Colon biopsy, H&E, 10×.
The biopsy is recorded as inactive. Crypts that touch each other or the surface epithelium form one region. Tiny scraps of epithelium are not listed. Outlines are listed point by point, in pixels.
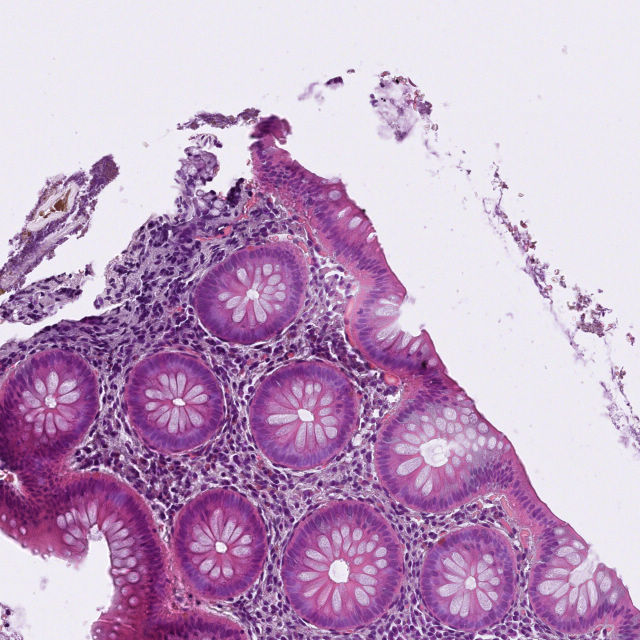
Epithelium makes up about 50% of the tissue, in 8 regions, 2 cut by the border.
Epithelium:
264,119 251,146 256,178 264,191 306,219 330,255 356,279 359,291 348,320 351,338 366,359 405,383 375,446 375,468 387,490 409,507 436,514 479,496 504,498 520,528 534,538 528,592 536,614 563,634 610,626 612,639 639,639 639,609 616,572 600,563 590,577 573,582 573,573 590,552 587,542 539,497 510,440 448,374 428,333 414,336 395,327 407,292 389,266 371,220 342,182 314,174 281,147 292,130 286,120 275,115; excluding 420,446 433,439 444,439 448,442 456,442 460,449 458,451 451,449 446,463 441,466 434,466 425,461
294,246 269,242 244,248 212,269 195,293 195,307 205,327 225,341 251,345 271,339 291,323 303,304 307,267
14,371 0,392 0,458 25,495 0,482 0,529 27,548 72,561 87,553 94,533 106,540 114,596 94,639 247,639 226,617 170,609 166,554 151,513 126,484 104,472 65,473 100,406 87,363 52,350
163,353 137,366 127,384 125,403 130,421 142,438 161,451 175,453 213,436 222,425 224,395 217,379 196,358
317,361 276,371 262,382 250,406 259,448 273,462 297,471 329,462 345,446 359,417 348,378
213,489 193,500 179,516 173,550 185,584 205,598 221,601 254,583 265,563 268,544 254,506 234,491
356,501 335,501 312,514 296,531 281,571 294,610 332,631 382,615 405,572 402,548 386,520
480,526 443,538 428,552 420,576 421,598 429,612 448,626 471,632 497,622 516,593 516,564 508,540